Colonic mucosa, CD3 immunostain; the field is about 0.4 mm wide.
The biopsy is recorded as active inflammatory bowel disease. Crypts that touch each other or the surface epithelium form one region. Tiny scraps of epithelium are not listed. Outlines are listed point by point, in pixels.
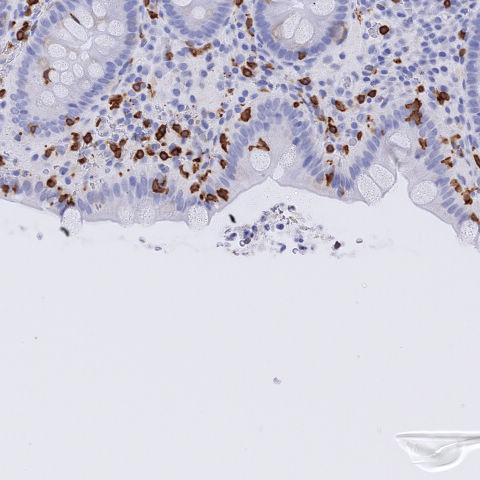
Epithelium:
479,252 479,203 464,195 441,125 416,97 382,113 345,160 324,150 308,113 298,104 273,96 242,116 222,143 217,166 195,183 157,163 125,168 77,190 38,176 0,171 0,199 48,212 62,224 76,210 81,224 110,221 126,227 171,221 190,228 195,222 208,226 216,213 268,178 281,187 369,206 385,196 400,172 412,203 450,225 457,238
139,0 57,0 47,9 8,97 10,122 22,136 46,142 82,121 132,59
160,0 170,25 187,40 208,41 220,32 236,0 190,0 181,5 177,3 179,0
255,0 259,37 278,59 300,62 316,57 348,37 352,0
479,10 470,23 463,58 464,103 479,149
Epithelium makes up about 50% of the tissue, in 5 regions, 5 cut by the border.